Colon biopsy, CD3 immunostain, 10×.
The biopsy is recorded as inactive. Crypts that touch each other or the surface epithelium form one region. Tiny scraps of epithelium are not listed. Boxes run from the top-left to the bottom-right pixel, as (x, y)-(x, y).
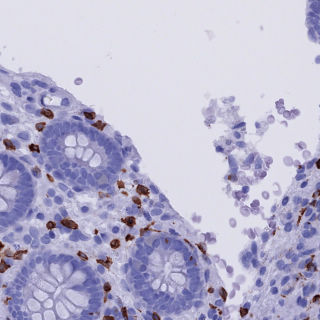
Epithelium:
(39, 119)-(127, 193)
(305, 0)-(319, 46)
(0, 150)-(38, 233)
(4, 250)-(105, 319)
(123, 232)-(205, 317)
Epithelium makes up about 30% of the tissue, in 5 regions, 3 cut by the border.